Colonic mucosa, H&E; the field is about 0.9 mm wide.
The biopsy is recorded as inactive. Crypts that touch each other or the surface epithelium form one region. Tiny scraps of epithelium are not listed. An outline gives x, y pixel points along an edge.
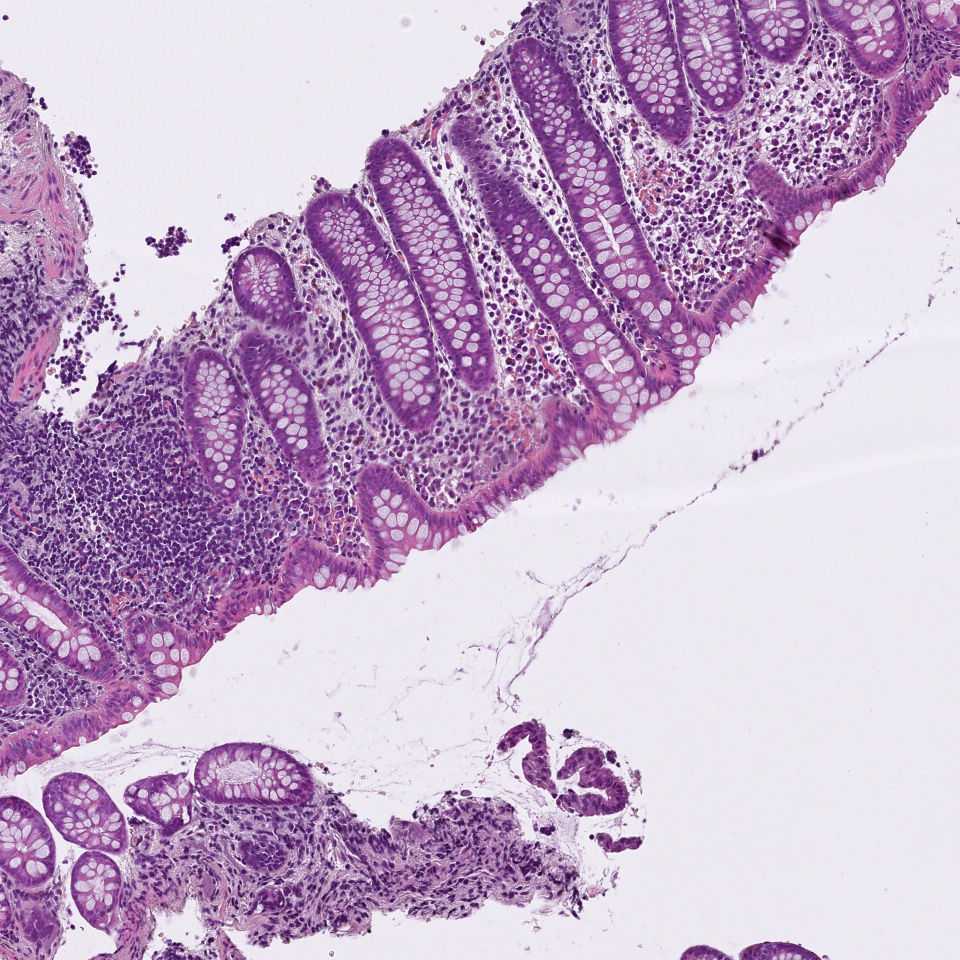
Epithelium:
(959, 58) (935, 65) (922, 79) (898, 81) (889, 93) (892, 118) (883, 142) (866, 163) (822, 188) (795, 188) (766, 162) (751, 164) (747, 178) (771, 214) (766, 243) (710, 309) (695, 314) (682, 306) (658, 271) (626, 199) (619, 167) (587, 116) (570, 74) (540, 41) (527, 38) (517, 42) (509, 54) (511, 80) (561, 188) (576, 233) (600, 280) (643, 335) (662, 352) (663, 368) (649, 368) (615, 325) (547, 220) (500, 166) (483, 120) (478, 115) (460, 116) (450, 129) (451, 143) (471, 174) (491, 230) (554, 325) (576, 374) (591, 393) (595, 413) (586, 415) (562, 400) (549, 401) (541, 410) (547, 440) (540, 452) (449, 511) (431, 510) (388, 467) (369, 467) (357, 484) (361, 519) (371, 544) (366, 561) (342, 560) (323, 547) (305, 542) (289, 555) (278, 582) (227, 596) (205, 627) (184, 631) (159, 617) (139, 618) (127, 633) (141, 675) (131, 682) (120, 680) (123, 667) (97, 629) (0, 539) (0, 577) (20, 596) (16, 600) (0, 588) (0, 618) (35, 640) (65, 667) (110, 686) (89, 711) (0, 743) (0, 776) (16, 776) (42, 766) (64, 751) (128, 724) (150, 703) (176, 695) (182, 670) (199, 663) (246, 617) (271, 615) (272, 607) (282, 606) (309, 586) (340, 591) (373, 587) (395, 574) (403, 565) (401, 559) (412, 549) (439, 550) (475, 532) (512, 502) (524, 499) (582, 458) (590, 446) (621, 439) (641, 415) (667, 403) (693, 383) (701, 360) (726, 329) (748, 318) (758, 296) (765, 293) (772, 276) (791, 258) (800, 236) (819, 214) (886, 180) (908, 139) (948, 93) (949, 80) (959, 77); excluding (26, 602) (31, 601) (47, 609) (66, 627) (66, 629) (63, 631) (49, 626) (40, 617) (32, 614) (29, 611)
(608, 0) (617, 73) (641, 116) (664, 140) (678, 146) (692, 132) (687, 77) (714, 112) (740, 103) (745, 65) (732, 0)
(737, 0) (751, 43) (762, 56) (779, 65) (798, 56) (811, 27) (807, 0)
(816, 0) (860, 69) (884, 78) (902, 64) (908, 34) (897, 0)
(917, 0) (917, 8) (922, 20) (932, 30) (959, 44) (959, 0)
(244, 251) (232, 266) (233, 293) (242, 311) (285, 333) (303, 334) (307, 317) (285, 258) (267, 247)
(388, 138) (370, 149) (368, 179) (410, 269) (350, 195) (319, 197) (306, 210) (305, 227) (344, 290) (385, 401) (406, 427) (421, 431) (435, 421) (442, 401) (431, 324) (472, 389) (486, 390) (497, 368) (483, 293) (457, 218) (416, 153)
(202, 349) (186, 368) (183, 416) (207, 483) (228, 506) (239, 500) (244, 484) (246, 404) (228, 360)
(253, 330) (237, 348) (252, 397) (289, 461) (308, 481) (320, 483) (327, 477) (328, 453) (311, 387) (272, 339)
(0, 642) (0, 706) (11, 707) (24, 698) (27, 682) (17, 660)
(315, 783) (303, 763) (270, 743) (232, 742) (207, 751) (192, 781) (186, 772) (150, 776) (130, 785) (124, 798) (167, 837) (192, 822) (195, 795) (218, 805) (285, 808) (310, 801)
(499, 744) (505, 751) (513, 749) (521, 740) (528, 741) (531, 749) (521, 761) (522, 771) (533, 786) (557, 794) (556, 805) (561, 810) (577, 813) (580, 817) (604, 816) (622, 811) (628, 803) (629, 793) (624, 782) (606, 766) (607, 759) (597, 748) (578, 749) (558, 772) (560, 780) (577, 776) (577, 786) (584, 792) (578, 794) (569, 789) (558, 795) (557, 785) (551, 778) (549, 746) (543, 728) (525, 722) (510, 731)
(0, 882) (0, 932) (3, 932) (12, 925) (15, 911) (9, 895)
(0, 797) (0, 867) (25, 887) (43, 885) (56, 868) (48, 819) (63, 839) (84, 850) (71, 870) (70, 893) (82, 917) (104, 930) (124, 885) (116, 858) (129, 843) (125, 817) (106, 790) (86, 774) (56, 776) (43, 789) (44, 815) (23, 799)
(239, 845) (244, 862) (258, 872) (274, 873) (285, 864) (287, 859) (281, 845) (264, 836) (255, 836)
(283, 891) (276, 886) (264, 888) (258, 894) (252, 906) (252, 910) (258, 914) (267, 914) (282, 909) (286, 902)
(596, 836) (598, 844) (607, 853) (619, 853) (627, 849) (637, 849) (642, 844) (641, 839) (638, 837) (624, 837) (614, 840) (606, 833) (599, 833)
(32, 902) (21, 908) (19, 924) (29, 940) (38, 948) (45, 950) (60, 934) (61, 925) (58, 918) (43, 904)
(680, 959) (734, 959) (713, 947) (705, 945) (691, 947) (682, 955)
(740, 956) (740, 959) (822, 959) (798, 944) (781, 941) (751, 946)
Epithelium makes up about 40% of the tissue, in 20 regions, 10 cut by the border.